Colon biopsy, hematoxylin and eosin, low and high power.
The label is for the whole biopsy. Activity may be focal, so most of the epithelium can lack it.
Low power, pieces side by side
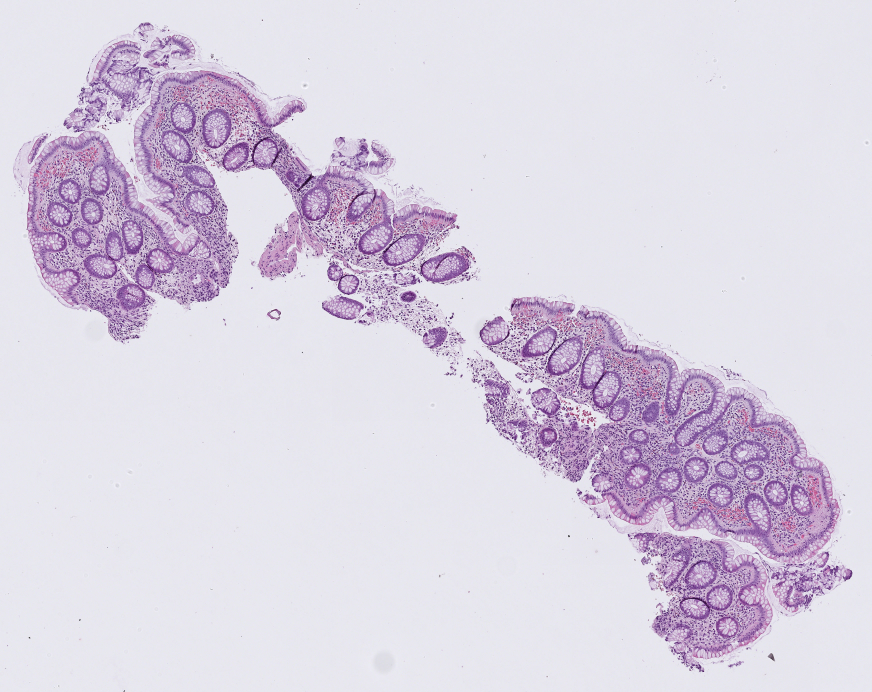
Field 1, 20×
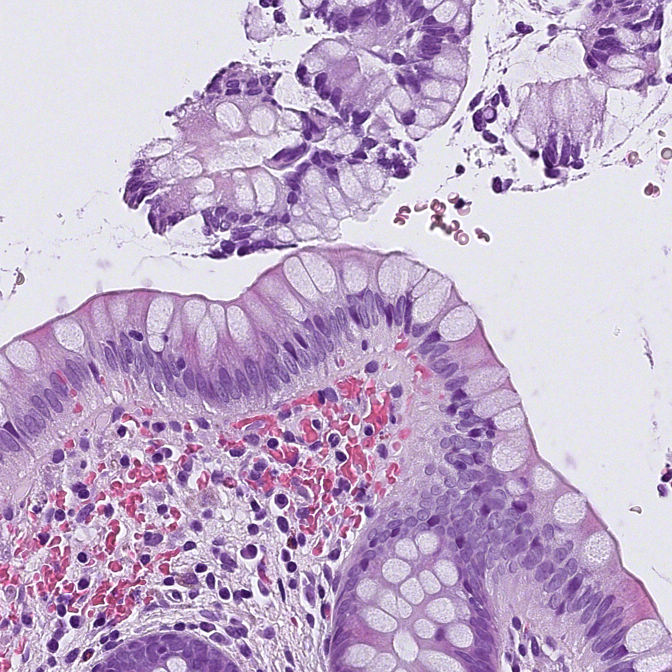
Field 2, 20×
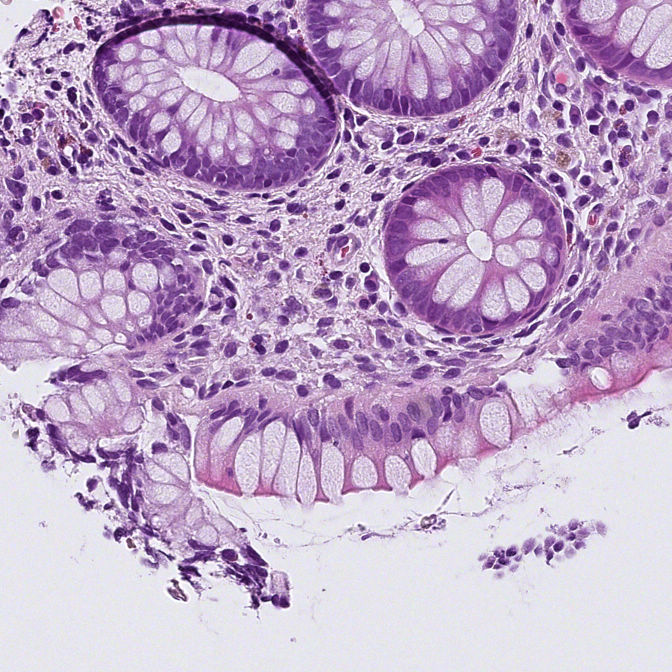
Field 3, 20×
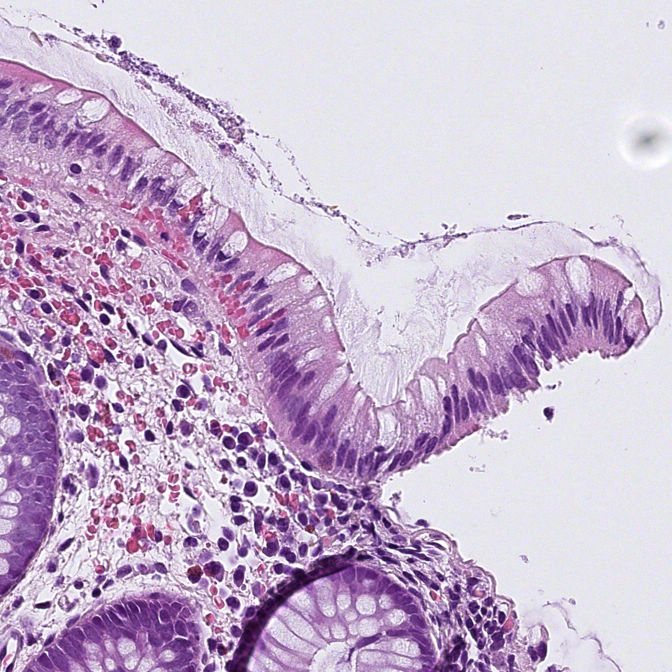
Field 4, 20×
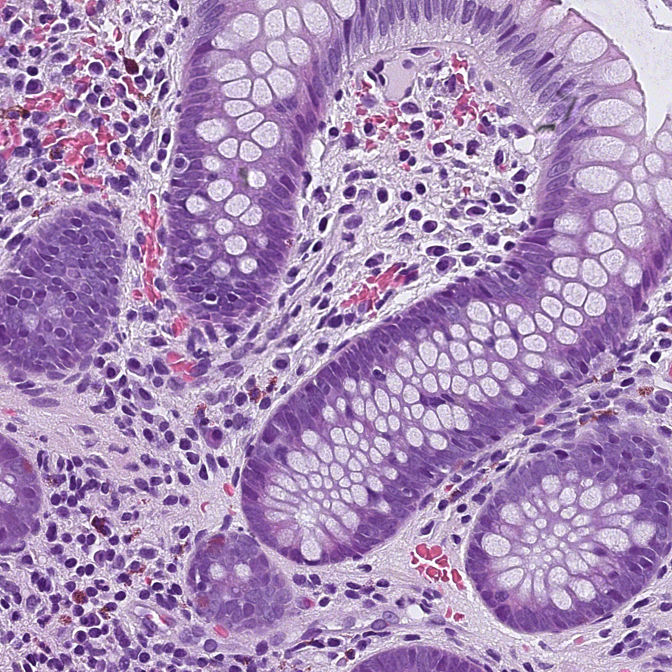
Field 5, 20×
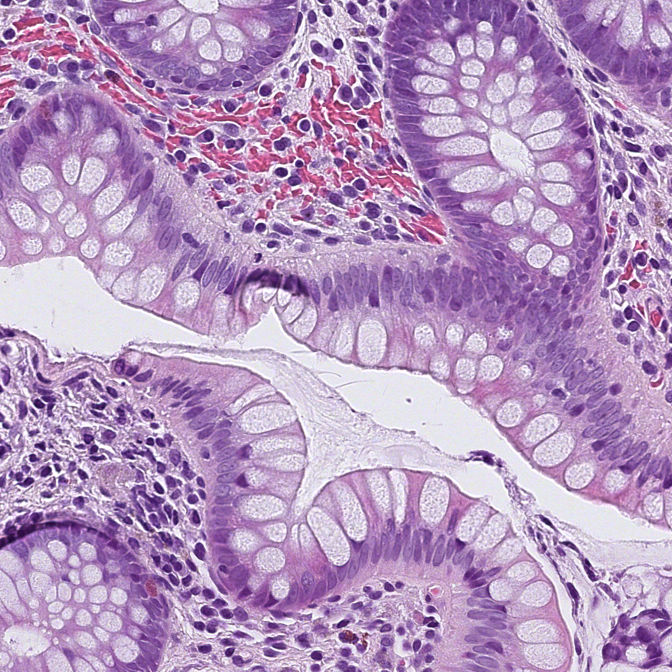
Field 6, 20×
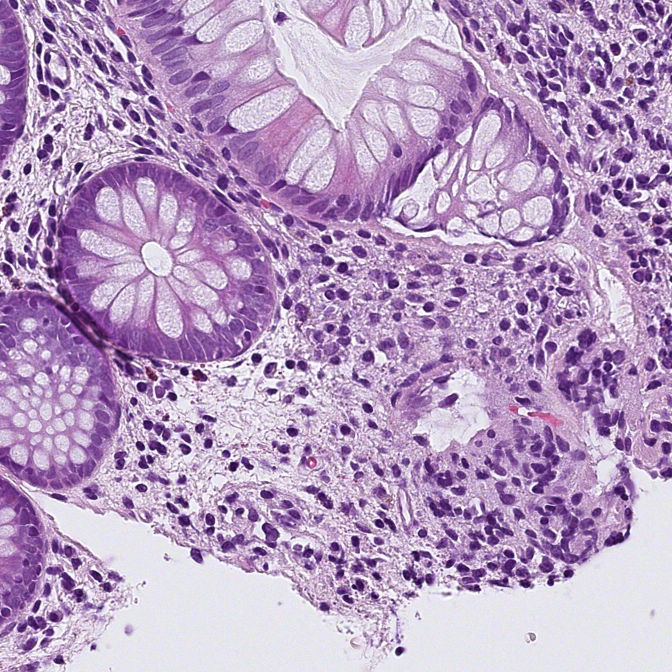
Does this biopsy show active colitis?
Colonic mucosa without active inflammation.